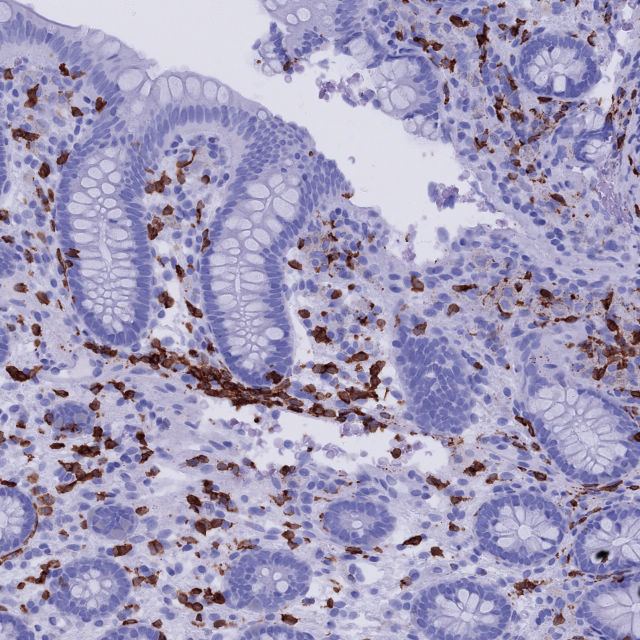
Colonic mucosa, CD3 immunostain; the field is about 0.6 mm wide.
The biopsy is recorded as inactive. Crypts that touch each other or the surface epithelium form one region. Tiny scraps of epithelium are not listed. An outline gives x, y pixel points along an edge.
Epithelium:
0,89 0,209 8,192 11,177 8,131 11,123 20,115 18,111 6,110 4,96
0,0 0,64 20,54 54,62 94,98 94,117 61,166 54,207 71,304 85,327 115,348 147,335 158,278 146,199 174,136 213,133 235,165 203,243 201,306 238,380 253,388 286,384 297,356 288,256 313,217 355,196 352,181 307,127 192,70 153,73 150,60 114,35
258,0 271,19 255,48 262,75 303,74 314,54 331,49 357,68 328,84 345,104 369,104 417,139 454,142 442,77 426,56 389,48 367,19 369,0
519,53 516,67 519,82 527,92 539,98 578,101 588,96 602,80 595,49 573,34 548,32 530,41
585,103 572,108 561,118 554,135 557,146 568,148 576,163 587,169 599,170 614,157 614,114
0,240 0,280 4,281 16,275 22,265 22,256 13,246
0,320 0,370 13,353 13,338 8,328
405,305 390,327 389,355 406,410 431,432 463,434 476,421 476,374 457,348 432,336 425,321
476,315 471,319 471,328 479,348 487,356 502,361 506,355 506,348 501,333 496,325
516,336 512,351 522,401 556,468 583,486 630,475 639,466 639,425 628,408 572,377 541,335
11,485 0,486 0,556 23,547 32,537 38,522 38,509 33,499
44,417 50,427 72,438 84,437 94,433 95,417 87,405 75,400 67,400 55,406
88,515 91,531 110,542 126,541 140,526 138,513 123,503 99,506
321,514 325,533 336,544 353,548 374,548 385,543 398,526 397,515 389,504 364,497 342,497
485,502 474,517 473,532 480,550 514,568 537,567 555,556 566,539 567,520 548,497 522,490
639,505 626,504 599,511 584,524 573,544 574,562 580,571 587,575 617,575 639,569
0,610 0,639 37,639 23,619 10,612
107,557 84,556 58,571 47,599 62,616 89,625 110,618 126,604 133,581 125,567
169,639 164,632 146,623 111,629 99,639
313,569 286,549 265,548 249,553 227,569 220,599 233,611 277,613 309,592
235,639 316,639 311,633 298,627 268,622 253,624
515,609 494,586 463,577 423,589 411,606 411,620 425,639 499,639 512,625
639,575 603,582 588,590 576,608 578,618 606,639 639,639
Epithelium makes up about 40% of the tissue, in 23 regions, 13 cut by the border.